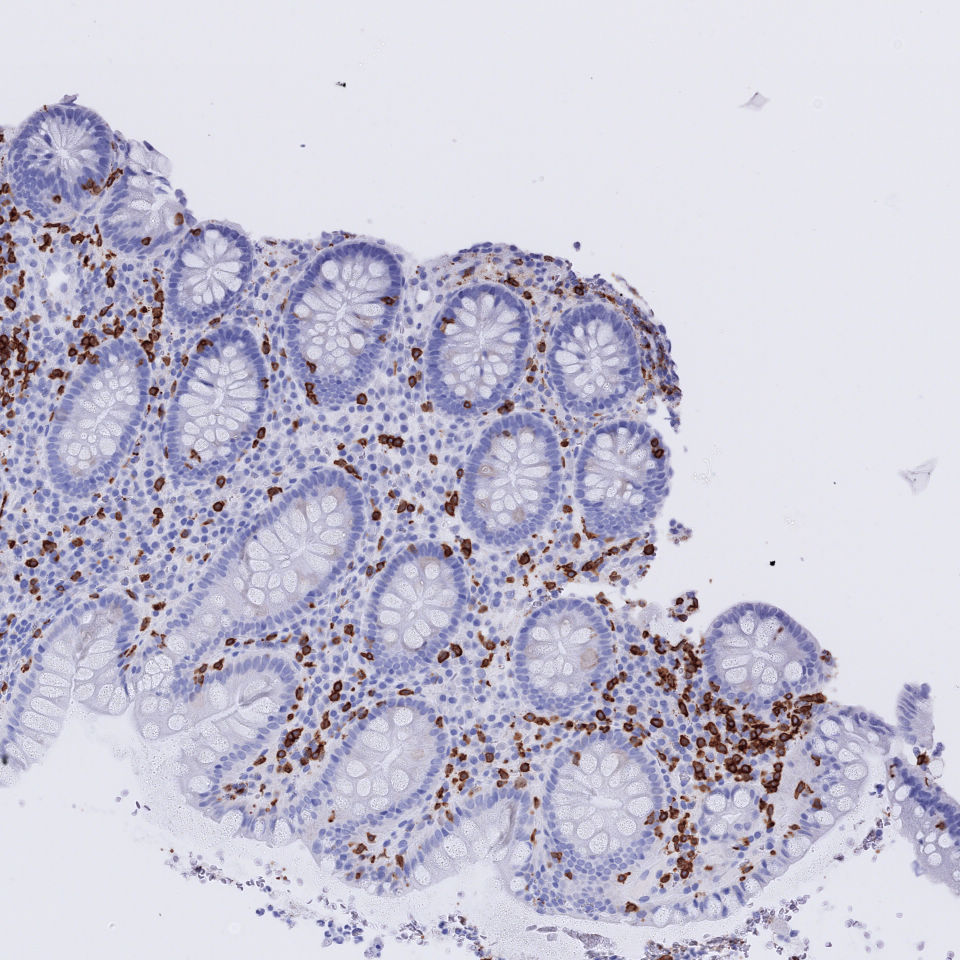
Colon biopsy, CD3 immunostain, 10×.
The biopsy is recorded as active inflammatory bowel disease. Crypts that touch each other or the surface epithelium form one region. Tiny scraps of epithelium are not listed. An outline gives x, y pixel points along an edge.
Epithelium:
85,107 43,108 11,143 12,190 30,214 44,219 73,215 100,191 114,143 108,125
132,142 100,211 101,236 118,254 144,259 189,230 168,272 167,308 177,322 197,328 246,291 254,266 251,243 222,223 194,229 187,199 172,186 169,159 148,143
376,243 348,243 324,253 288,298 284,327 291,367 309,400 330,410 349,402 373,379 400,308 402,269
132,342 114,341 91,355 53,414 46,464 53,485 68,496 85,499 100,490 139,431 150,367
238,325 203,339 175,388 164,455 182,481 201,482 231,466 262,426 268,368 253,334
508,289 490,284 467,287 447,303 433,324 426,355 427,386 447,417 482,415 510,394 526,371 531,320 524,304
601,304 565,315 548,353 560,402 585,416 613,409 643,385 644,366 632,327
0,736 0,787 7,787 59,735 71,698 87,714 120,716 130,707 145,742 179,738 175,756 144,769 155,776 149,784 173,781 204,818 234,821 232,838 269,847 300,840 317,867 332,860 332,877 384,898 421,891 485,860 500,890 526,911 655,929 726,919 854,811 870,779 866,756 879,751 883,779 874,791 886,795 890,817 913,845 915,872 959,895 959,804 903,752 892,753 895,743 916,754 935,745 926,682 904,686 895,724 860,706 824,707 791,758 798,797 778,843 734,881 681,897 623,897 664,838 666,790 643,742 618,728 589,731 553,759 541,827 531,791 498,784 456,802 412,851 390,860 373,850 379,834 423,805 450,756 443,717 424,699 390,697 361,712 284,804 238,801 230,791 234,774 293,720 302,681 288,659 268,652 199,676 193,670 225,641 272,633 309,614 349,569 366,532 367,502 333,467 305,476 257,513 142,647 135,644 141,614 129,597 110,591 81,600 37,646
526,413 504,417 484,431 463,474 462,518 478,540 493,548 517,548 538,535 560,499 564,459 548,424
644,423 622,420 598,428 578,457 575,496 585,535 598,548 634,536 670,494 666,446
449,546 424,541 402,550 373,587 362,639 367,661 381,675 402,678 423,669 458,632 469,582
581,598 537,607 518,633 513,673 523,700 539,711 572,711 598,691 617,659 609,626
701,640 711,691 754,712 817,691 832,673 833,660 812,633 769,604 732,607
757,788 741,782 710,788 700,801 696,829 702,839 717,846 748,839 760,825 766,810 766,802
Epithelium makes up about 55% of the tissue, in 14 regions, 1 cut by the border.